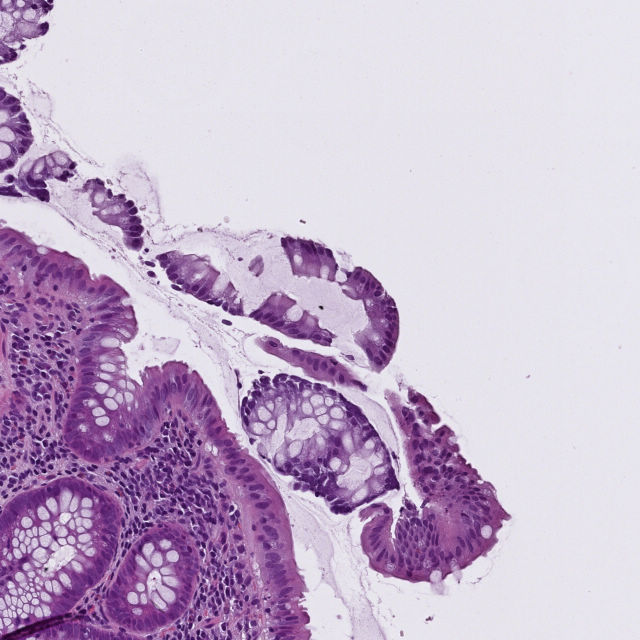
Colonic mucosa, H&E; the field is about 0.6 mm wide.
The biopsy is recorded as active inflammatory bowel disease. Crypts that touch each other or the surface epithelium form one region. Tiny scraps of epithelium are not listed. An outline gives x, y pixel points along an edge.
Epithelium makes up about 55% of the tissue, in 9 regions, 4 cut by the border.
Epithelium:
(0, 87) (0, 173) (15, 166) (30, 148) (34, 137) (31, 123) (19, 100)
(54, 0) (0, 0) (0, 66) (13, 62) (27, 40) (47, 32) (49, 26) (44, 17) (52, 9)
(0, 223) (0, 260) (7, 272) (22, 273) (34, 290) (69, 293) (91, 313) (91, 324) (77, 343) (78, 376) (64, 440) (85, 460) (102, 462) (147, 442) (171, 407) (182, 409) (250, 522) (268, 592) (265, 639) (310, 639) (290, 517) (263, 462) (323, 498) (335, 513) (357, 511) (365, 522) (361, 548) (370, 566) (389, 578) (443, 580) (462, 570) (464, 559) (477, 559) (495, 546) (506, 511) (491, 484) (465, 460) (455, 434) (425, 395) (410, 386) (404, 404) (395, 393) (386, 393) (423, 499) (419, 507) (410, 503) (395, 520) (384, 500) (399, 486) (392, 455) (361, 409) (335, 389) (367, 390) (344, 364) (272, 336) (258, 341) (266, 353) (306, 375) (262, 378) (239, 409) (242, 425) (262, 455) (259, 461) (230, 430) (199, 374) (185, 364) (169, 361) (148, 367) (138, 381) (128, 374) (121, 346) (134, 339) (139, 325) (124, 288) (91, 273) (67, 252) (37, 244)
(60, 149) (34, 157) (31, 164) (19, 173) (19, 183) (24, 191) (46, 201) (50, 195) (50, 182) (63, 183) (72, 177) (76, 163)
(87, 181) (82, 191) (87, 195) (95, 216) (110, 227) (118, 229) (127, 248) (136, 252) (141, 250) (145, 243) (145, 230) (135, 204) (122, 193) (116, 193) (99, 179)
(157, 258) (169, 279) (183, 292) (232, 316) (253, 319) (295, 340) (311, 341) (326, 347) (333, 341) (333, 334) (322, 328) (314, 315) (284, 293) (273, 293) (257, 308) (247, 311) (245, 301) (234, 284) (224, 282) (222, 275) (204, 257) (171, 250)
(285, 238) (282, 247) (293, 273) (309, 278) (325, 277) (339, 285) (346, 298) (362, 305) (367, 325) (358, 334) (356, 343) (365, 356) (367, 368) (376, 373) (393, 358) (400, 335) (400, 317) (393, 299) (371, 273) (361, 267) (351, 269) (341, 265) (332, 251) (321, 244)
(12, 500) (0, 514) (0, 639) (143, 639) (65, 620) (116, 554) (117, 501) (74, 478)
(176, 524) (151, 530) (120, 568) (106, 595) (107, 613) (119, 625) (147, 633) (176, 620) (190, 604) (201, 563) (189, 534)